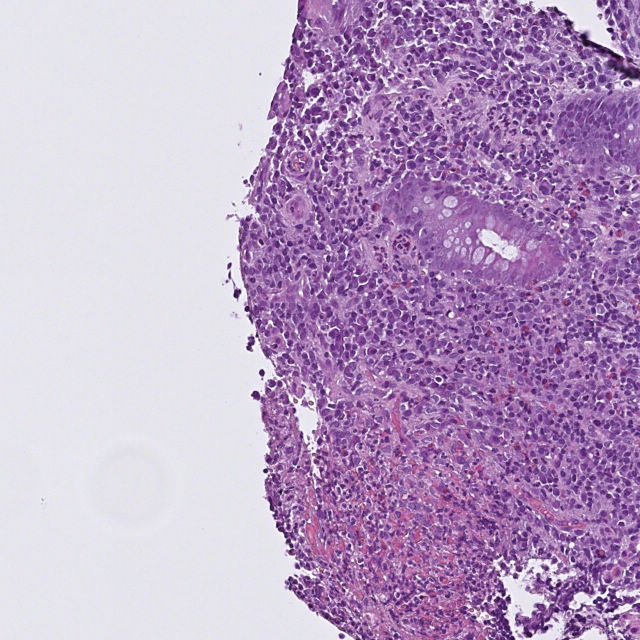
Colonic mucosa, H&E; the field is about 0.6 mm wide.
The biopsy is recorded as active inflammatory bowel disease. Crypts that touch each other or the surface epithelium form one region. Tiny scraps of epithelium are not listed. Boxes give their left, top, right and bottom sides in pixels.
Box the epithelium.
left=297, top=0, right=368, bottom=34
left=554, top=86, right=639, bottom=178
left=383, top=176, right=563, bottom=287
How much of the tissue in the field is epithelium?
About 10%.